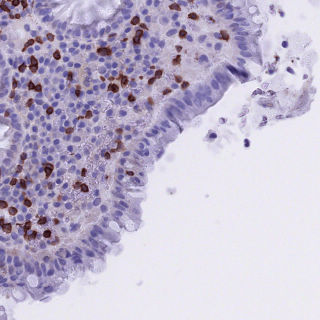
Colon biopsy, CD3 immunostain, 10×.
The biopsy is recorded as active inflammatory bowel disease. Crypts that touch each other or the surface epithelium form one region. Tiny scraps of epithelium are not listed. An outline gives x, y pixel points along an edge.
Epithelium:
(0, 51) (0, 181) (12, 169) (23, 138) (20, 118) (16, 111) (6, 103) (11, 74) (7, 61)
(256, 0) (203, 0) (229, 41) (229, 57) (197, 84) (172, 97) (154, 123) (123, 152) (116, 164) (105, 213) (77, 240) (55, 251) (39, 253) (0, 245) (0, 298) (15, 303) (49, 298) (72, 278) (97, 273) (106, 257) (121, 249) (122, 234) (139, 229) (148, 174) (166, 148) (194, 119) (221, 100) (231, 85) (250, 81) (251, 63) (262, 63) (263, 26)
(34, 0) (34, 9) (42, 22) (59, 33) (78, 39) (97, 39) (115, 33) (134, 8) (134, 0)
Epithelium makes up about 30% of the tissue, in 3 regions, 3 cut by the border.